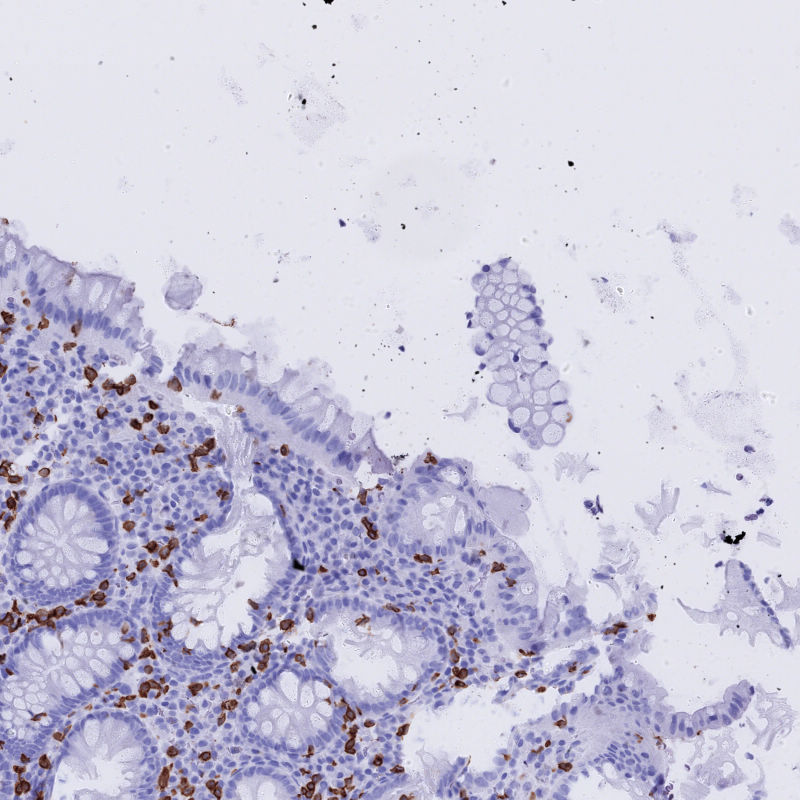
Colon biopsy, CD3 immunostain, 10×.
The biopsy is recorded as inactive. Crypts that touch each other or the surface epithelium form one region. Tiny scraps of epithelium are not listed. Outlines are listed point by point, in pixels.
Epithelium:
(0, 225) (0, 297) (20, 294) (45, 328) (74, 339) (91, 337) (129, 361) (138, 353) (142, 386) (233, 409) (230, 416) (220, 416) (217, 506) (150, 580) (151, 625) (167, 662) (201, 673) (230, 661) (262, 634) (302, 569) (291, 517) (264, 475) (269, 448) (246, 415) (261, 419) (278, 440) (347, 476) (363, 462) (374, 474) (384, 473) (390, 460) (373, 432) (359, 436) (344, 407) (320, 388) (309, 388) (300, 370) (286, 367) (275, 381) (261, 375) (256, 349) (190, 341) (160, 380) (163, 358) (153, 343) (155, 332) (144, 325) (144, 305) (134, 285) (27, 246); excluding (216, 624) (216, 642) (213, 647) (208, 647) (204, 640) (199, 637) (191, 646) (187, 644) (191, 628) (199, 628) (202, 624) (211, 622); excluding (270, 546) (274, 554) (270, 558) (265, 558) (267, 567) (265, 574) (266, 589) (259, 596) (251, 597) (246, 602) (246, 613) (251, 620) (250, 628) (247, 631) (243, 628) (244, 624) (239, 623) (237, 631) (233, 632) (227, 642) (224, 643) (222, 640) (224, 628) (217, 617) (218, 608) (227, 595) (223, 587) (231, 580) (235, 570) (241, 563) (242, 557) (257, 557) (264, 552) (266, 547); excluding (241, 529) (238, 541) (227, 550) (222, 547) (217, 548) (214, 551) (210, 549) (206, 551) (204, 549) (205, 545) (203, 540) (207, 537) (226, 534) (237, 525)
(501, 256) (471, 279) (481, 329) (473, 351) (492, 373) (486, 398) (506, 409) (509, 430) (532, 450) (553, 447) (573, 420) (570, 413) (556, 416) (570, 405) (569, 388) (549, 361) (537, 289) (511, 256)
(70, 480) (42, 490) (9, 539) (10, 582) (20, 597) (35, 605) (67, 604) (92, 595) (112, 573) (119, 554) (114, 512) (92, 489)
(419, 457) (383, 509) (382, 534) (391, 548) (417, 561) (450, 559) (470, 548) (491, 556) (489, 599) (497, 626) (517, 652) (536, 665) (527, 679) (509, 677) (491, 703) (503, 706) (522, 689) (571, 692) (595, 668) (600, 650) (593, 636) (606, 643) (611, 672) (599, 677) (590, 694) (574, 693) (548, 713) (511, 725) (507, 745) (495, 751) (489, 769) (470, 767) (467, 756) (451, 761) (446, 752) (435, 755) (421, 749) (416, 753) (421, 771) (403, 768) (360, 799) (473, 799) (506, 772) (520, 733) (542, 728) (586, 732) (591, 738) (585, 753) (565, 766) (548, 799) (571, 799) (571, 785) (580, 775) (589, 778) (591, 769) (602, 776) (599, 788) (609, 784) (634, 799) (673, 799) (666, 741) (692, 743) (700, 755) (704, 733) (729, 730) (762, 692) (760, 686) (742, 679) (720, 699) (691, 713) (677, 710) (667, 702) (667, 690) (635, 659) (648, 653) (653, 636) (642, 622) (658, 608) (657, 589) (634, 572) (637, 555) (591, 574) (622, 601) (619, 613) (595, 623) (587, 615) (588, 589) (577, 585) (573, 575) (542, 595) (535, 564) (517, 542) (530, 525) (530, 500) (522, 491) (481, 485) (458, 458)
(136, 607) (116, 601) (31, 628) (0, 664) (0, 799) (14, 799) (16, 764) (43, 756) (66, 719) (138, 662) (143, 643)
(446, 637) (418, 615) (358, 595) (313, 600) (304, 617) (324, 638) (311, 642) (304, 663) (284, 663) (248, 689) (240, 734) (282, 755) (327, 748) (357, 719) (403, 707) (440, 678) (450, 659); excluding (335, 636) (348, 632) (354, 638) (346, 637) (343, 644) (356, 647) (360, 651) (360, 657) (367, 653) (373, 655) (375, 649) (380, 651) (382, 657) (389, 655) (395, 661) (398, 674) (395, 677) (390, 675) (386, 685) (378, 683) (372, 691) (368, 691) (367, 687) (360, 685) (353, 677) (335, 675) (334, 669) (338, 662) (338, 654) (334, 648)
(676, 599) (696, 622) (708, 621) (718, 624) (720, 636) (726, 630) (738, 635) (746, 632) (748, 642) (753, 647) (756, 636) (764, 633) (771, 643) (789, 651) (798, 643) (781, 624) (772, 604) (765, 599) (754, 580) (752, 569) (739, 559) (730, 558) (721, 566) (725, 582) (720, 592) (724, 597) (719, 598) (710, 611) (691, 608) (681, 599)
(159, 743) (148, 727) (127, 711) (91, 712) (78, 720) (62, 738) (38, 799) (52, 799) (53, 784) (62, 764) (81, 778) (84, 775) (96, 777) (97, 768) (92, 759) (101, 756) (110, 761) (118, 754) (121, 758) (117, 762) (122, 766) (121, 774) (127, 785) (120, 786) (113, 795) (96, 789) (80, 789) (71, 799) (159, 799) (165, 766)
(221, 799) (258, 799) (260, 787) (267, 782) (272, 784) (276, 799) (305, 799) (291, 776) (264, 765) (236, 771) (226, 783)
(730, 735) (712, 736) (716, 747) (710, 746) (707, 759) (693, 769) (692, 775) (696, 780) (702, 780) (706, 786) (713, 786) (720, 791) (738, 785) (746, 778) (733, 756) (738, 745)
Epithelium makes up about 55% of the tissue, in 10 regions, 6 cut by the border.